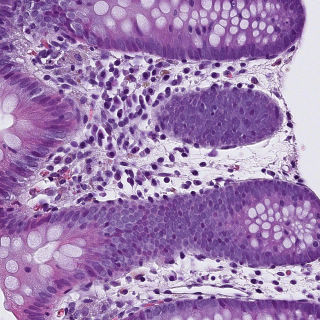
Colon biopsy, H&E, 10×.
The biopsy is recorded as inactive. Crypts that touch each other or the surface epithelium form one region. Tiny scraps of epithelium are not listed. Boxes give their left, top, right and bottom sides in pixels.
Epithelium makes up about 60% of the tissue, in 3 regions, 2 cut by the border.
Epithelium:
left=0, top=0, right=319, bottom=319
left=155, top=86, right=284, bottom=149
left=122, top=297, right=319, bottom=319